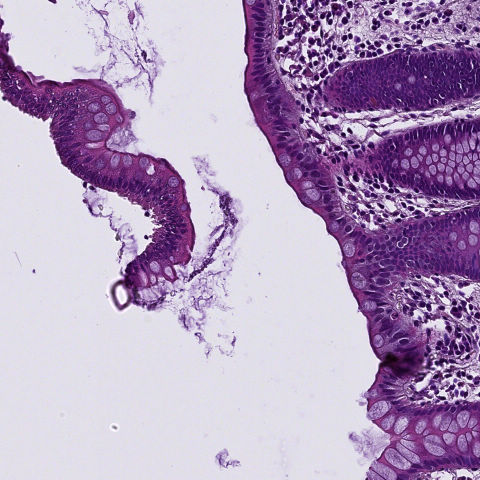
Colonic mucosa, H&E; the field is about 0.4 mm wide.
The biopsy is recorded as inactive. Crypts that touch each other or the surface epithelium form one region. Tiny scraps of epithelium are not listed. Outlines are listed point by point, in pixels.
Epithelium:
0,11 4,98 49,122 57,152 71,172 152,213 157,224 152,240 128,265 121,285 130,302 156,309 193,259 196,233 185,182 166,160 121,149 117,136 130,127 129,117 109,86 96,79 35,81 8,54
242,0 245,94 288,184 337,242 379,360 366,393 367,411 389,442 366,479 417,479 431,472 479,470 479,401 413,401 410,383 424,361 425,346 393,302 394,291 413,276 459,276 479,283 479,205 381,230 358,224 344,209 330,168 302,138 298,107 274,59 273,0
479,53 398,51 352,62 328,82 326,98 349,112 427,111 479,95
479,117 400,130 381,141 368,162 394,184 429,197 479,200
Epithelium makes up about 55% of the tissue, in 4 regions, 4 cut by the border.